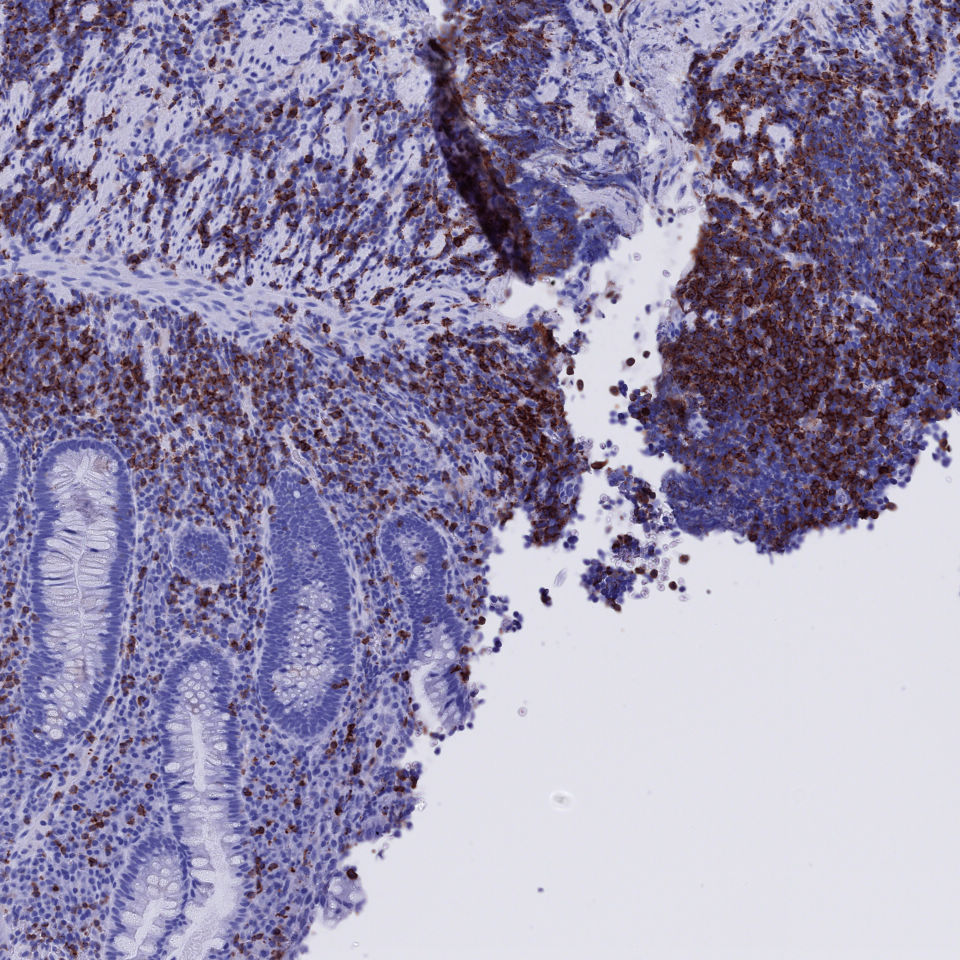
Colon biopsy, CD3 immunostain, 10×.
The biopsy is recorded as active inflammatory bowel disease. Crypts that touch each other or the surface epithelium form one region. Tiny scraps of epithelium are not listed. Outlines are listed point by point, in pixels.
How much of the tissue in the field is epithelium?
About 15%.
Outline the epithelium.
(0, 434) (0, 533) (8, 524) (20, 476) (20, 458) (12, 443)
(96, 440) (59, 443) (34, 479) (33, 651) (18, 731) (34, 759) (57, 753) (89, 725) (118, 663) (135, 507) (123, 457)
(286, 471) (271, 484) (273, 581) (258, 685) (279, 728) (309, 739) (339, 715) (354, 673) (352, 582) (317, 490)
(176, 537) (176, 561) (192, 577) (203, 583) (221, 581) (235, 566) (230, 551) (221, 537) (214, 532) (188, 528)
(401, 515) (385, 525) (381, 550) (412, 622) (411, 642) (401, 659) (402, 680) (410, 687) (424, 669) (424, 695) (441, 725) (455, 733) (473, 712) (474, 699) (467, 683) (469, 639) (447, 593) (447, 549) (433, 527)
(212, 646) (197, 646) (177, 661) (155, 695) (172, 834) (152, 834) (130, 853) (111, 906) (105, 959) (169, 959) (193, 923) (192, 912) (216, 894) (215, 882) (203, 874) (228, 876) (232, 907) (214, 921) (215, 943) (202, 959) (228, 957) (255, 905) (259, 879) (240, 796) (243, 754) (233, 670)
(355, 867) (342, 868) (331, 878) (321, 915) (321, 924) (326, 929) (335, 929) (351, 915) (359, 916) (367, 905) (367, 893)